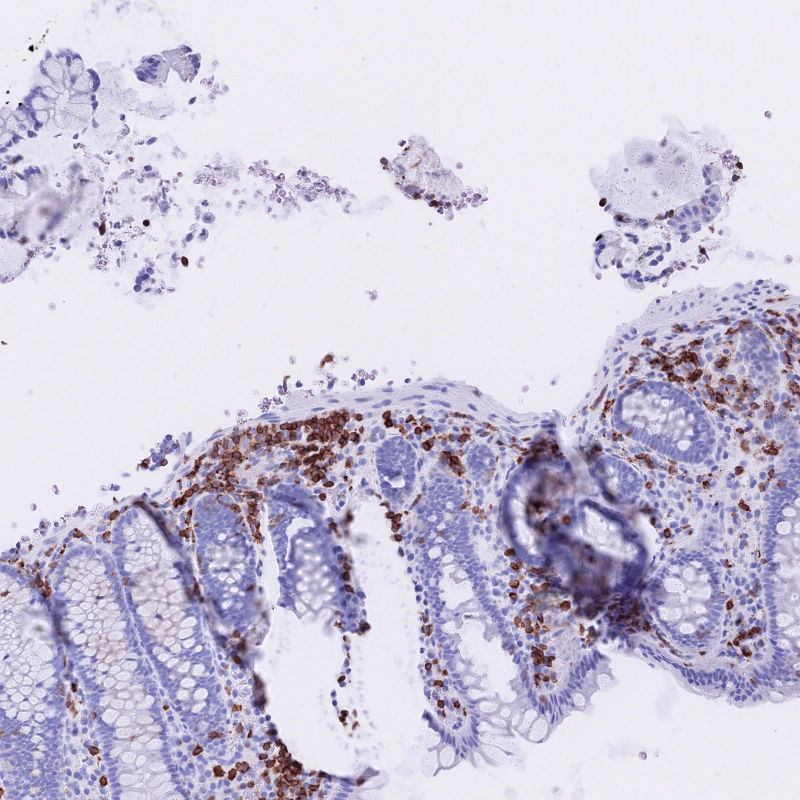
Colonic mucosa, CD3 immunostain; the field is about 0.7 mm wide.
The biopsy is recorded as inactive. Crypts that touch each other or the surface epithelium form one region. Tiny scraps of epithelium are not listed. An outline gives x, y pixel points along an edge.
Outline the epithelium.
(79, 54) (67, 48) (49, 51) (38, 66) (40, 80) (14, 110) (0, 109) (0, 155) (56, 124) (58, 100) (65, 91) (70, 104) (76, 102) (86, 110) (99, 106) (100, 78) (94, 69) (84, 66)
(199, 60) (187, 46) (180, 46) (149, 56) (142, 61) (135, 75) (139, 81) (149, 85) (163, 83) (171, 69) (180, 77) (195, 77) (199, 69)
(30, 205) (18, 209) (11, 216) (0, 215) (0, 238) (2, 240) (18, 244) (25, 244) (30, 240) (28, 236) (28, 220) (33, 210)
(0, 173) (0, 199) (27, 199) (32, 192) (39, 193) (36, 215) (44, 221) (37, 233) (39, 239) (43, 239) (61, 226) (64, 204) (59, 192) (52, 188) (43, 189) (49, 179) (49, 173) (45, 168) (31, 165) (21, 172)
(715, 164) (706, 163) (701, 168) (705, 183) (703, 194) (691, 202) (672, 208) (666, 215) (667, 228) (672, 233) (684, 236) (699, 231) (704, 225) (711, 224) (721, 211) (723, 196) (720, 184) (723, 175)
(618, 397) (614, 423) (629, 438) (687, 464) (704, 463) (712, 454) (715, 431) (706, 412) (684, 390) (664, 381) (637, 381)
(744, 327) (737, 347) (749, 372) (759, 383) (777, 384) (782, 377) (782, 369) (776, 349) (760, 331) (751, 326)
(235, 505) (213, 497) (197, 506) (196, 566) (164, 515) (139, 500) (116, 522) (111, 555) (90, 545) (72, 549) (53, 566) (49, 587) (0, 561) (5, 799) (66, 799) (71, 669) (86, 693) (111, 799) (192, 799) (160, 687) (216, 761) (229, 757) (227, 708) (202, 603) (239, 634) (260, 616) (256, 554); excluding (42, 619) (48, 624) (48, 626) (46, 628) (39, 623) (35, 623) (31, 626) (30, 632) (33, 635) (36, 635) (40, 640) (44, 642) (44, 644) (52, 652) (52, 655) (49, 659) (41, 661) (36, 676) (31, 677) (30, 673) (33, 671) (32, 670) (33, 665) (30, 663) (27, 657) (25, 657) (23, 661) (20, 661) (19, 659) (22, 657) (22, 653) (25, 650) (27, 645) (29, 645) (32, 650) (30, 653) (31, 656) (33, 657) (39, 656) (37, 651) (31, 649) (34, 643) (33, 637) (27, 637) (23, 639) (22, 636) (24, 629) (29, 624) (31, 619)
(280, 488) (268, 502) (269, 530) (280, 565) (280, 605) (299, 616) (310, 612) (317, 617) (329, 610) (328, 631) (363, 634) (350, 566) (318, 503) (301, 486)
(392, 438) (385, 441) (376, 452) (377, 481) (380, 491) (391, 503) (401, 504) (409, 499) (414, 491) (417, 454) (407, 442)
(448, 455) (429, 474) (424, 500) (416, 511) (418, 569) (431, 606) (439, 657) (465, 705) (468, 722) (459, 733) (447, 729) (428, 711) (421, 718) (439, 738) (431, 749) (439, 754) (449, 747) (456, 766) (463, 760) (473, 764) (476, 753) (486, 755) (482, 722) (511, 737) (520, 731) (526, 712) (533, 710) (536, 721) (543, 720) (550, 734) (572, 711) (590, 708) (591, 696) (600, 690) (598, 677) (612, 678) (611, 659) (592, 649) (570, 666) (551, 693) (536, 689) (529, 666) (493, 598) (472, 530) (469, 499) (451, 472) (454, 463); excluding (445, 624) (452, 621) (456, 629) (461, 629) (465, 620) (479, 621) (484, 627) (483, 637) (487, 642) (495, 637) (500, 639) (501, 649) (512, 658) (516, 667) (516, 674) (508, 684) (516, 695) (512, 701) (503, 701) (499, 695) (476, 698) (471, 696) (473, 689) (485, 691) (480, 684) (486, 676) (472, 670) (473, 660) (463, 657) (458, 647) (462, 641) (460, 634) (450, 633) (444, 628); excluding (449, 565) (455, 566) (455, 570) (449, 575) (450, 578) (458, 584) (469, 581) (474, 594) (471, 599) (462, 602) (454, 609) (449, 609) (446, 602) (440, 597) (443, 591) (439, 584) (444, 577) (443, 569)
(531, 455) (506, 484) (499, 505) (515, 557) (558, 572) (566, 589) (583, 600) (645, 590) (651, 613) (680, 647) (703, 652) (713, 644) (726, 602) (712, 556) (721, 523) (707, 521) (698, 539) (647, 583) (649, 550) (637, 516) (590, 499) (573, 507) (575, 475) (564, 454)
(589, 458) (589, 476) (605, 500) (615, 506) (625, 506) (639, 498) (642, 481) (631, 466) (611, 455) (592, 455)
(784, 414) (773, 427) (781, 457) (764, 497) (761, 578) (769, 618) (764, 659) (747, 667) (718, 661) (691, 663) (609, 626) (597, 631) (602, 644) (617, 642) (613, 652) (669, 671) (692, 693) (725, 696) (740, 708) (799, 696) (799, 575) (780, 573) (782, 567) (799, 567) (799, 428)
(379, 771) (367, 766) (351, 775) (335, 774) (333, 776) (333, 795) (330, 799) (365, 799) (362, 796) (362, 793) (368, 789) (365, 784) (378, 777)
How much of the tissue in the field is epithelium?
About 45%.